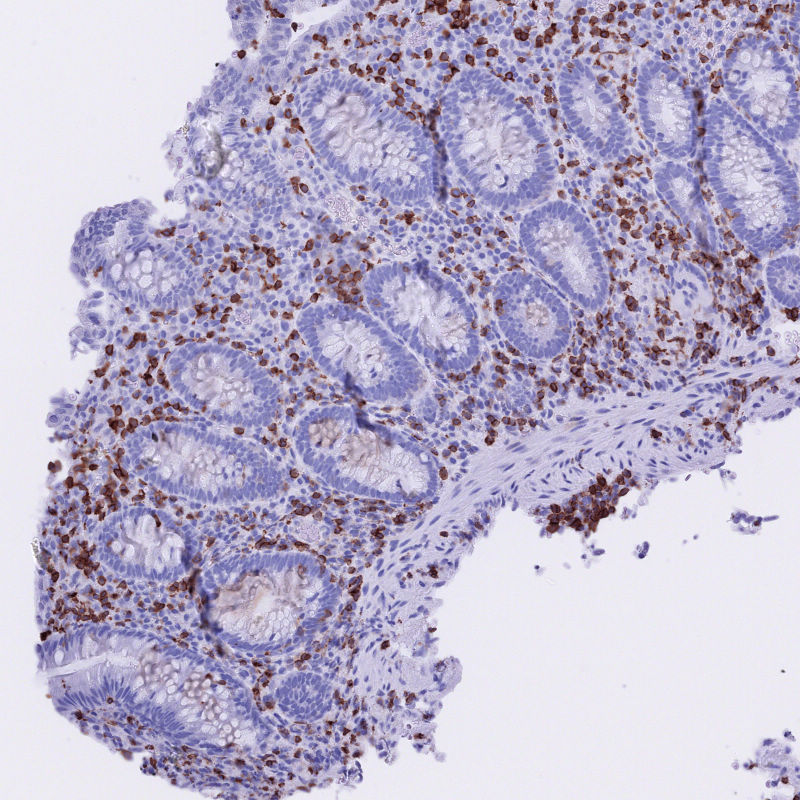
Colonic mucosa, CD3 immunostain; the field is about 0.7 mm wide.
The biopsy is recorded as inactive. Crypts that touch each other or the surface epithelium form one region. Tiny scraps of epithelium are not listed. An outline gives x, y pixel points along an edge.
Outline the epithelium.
381,0 229,0 239,51 190,109 183,141 194,173 233,210 264,223 292,214 292,181 253,141 248,117 303,66 345,40; excluding 348,1 348,3 331,19 326,20 319,24 312,25 306,32 293,42 291,41 292,34 295,31 302,29 304,26 302,23 297,23 293,21 292,14 294,12 297,14 301,14 304,12 308,12 315,7 327,7 335,5 343,0
558,168 524,100 479,69 463,73 442,100 442,137 378,88 344,73 322,76 305,98 302,118 315,155 341,178 395,204 421,202 437,191 448,149 460,175 494,209 547,198
571,62 559,77 561,108 571,132 593,156 623,161 634,144 634,135 619,103 588,64
650,60 642,66 635,90 642,128 664,155 683,160 696,148 698,99 678,70
799,0 789,20 795,67 767,35 739,36 722,65 732,104 705,117 708,182 738,237 766,255 791,248 799,234 798,175 776,146 799,136
77,232 70,270 81,280 90,278 133,307 156,314 194,308 200,300 202,276 154,237 148,204 134,200 104,208
543,205 524,219 518,231 520,241 540,269 586,312 595,311 612,292 601,242 588,220 570,203 556,200
669,163 656,176 657,188 699,247 711,251 717,246 718,231 702,183 687,168
787,255 768,265 766,281 773,298 782,307 797,314 799,313 799,257
97,292 82,301 79,306 79,323 73,333 72,345 75,349 87,352 91,350 97,351 107,335 104,318 97,309 99,306 99,294
169,361 174,388 218,423 268,428 282,415 282,388 242,350 221,343 189,345
422,261 397,261 369,271 363,290 385,327 345,303 324,303 303,312 298,325 313,358 351,394 387,403 412,398 422,389 427,375 397,336 443,372 467,370 480,356 472,305 456,284
503,277 493,293 493,303 499,326 508,342 520,353 536,360 553,359 560,355 571,336 571,322 566,307 540,280 530,274 516,273
74,393 69,393 63,388 49,398 51,406 45,419 45,424 49,428 58,426 74,412 77,397
101,527 95,556 126,578 175,583 200,562 193,530 163,510 134,507
127,444 133,468 143,480 194,501 233,505 264,501 286,490 284,474 266,455 218,433 156,422
298,424 299,455 333,488 416,504 430,499 439,487 431,449 348,408 315,410
36,648 53,707 65,718 119,704 171,741 216,755 249,757 268,747 272,730 244,683 203,654 110,625 56,635
221,558 205,575 200,614 212,633 238,650 282,654 297,649 325,626 340,602 338,581 313,555
290,675 273,694 274,703 300,723 315,724 333,707 332,685 324,678 309,672
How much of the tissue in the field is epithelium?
About 40%.